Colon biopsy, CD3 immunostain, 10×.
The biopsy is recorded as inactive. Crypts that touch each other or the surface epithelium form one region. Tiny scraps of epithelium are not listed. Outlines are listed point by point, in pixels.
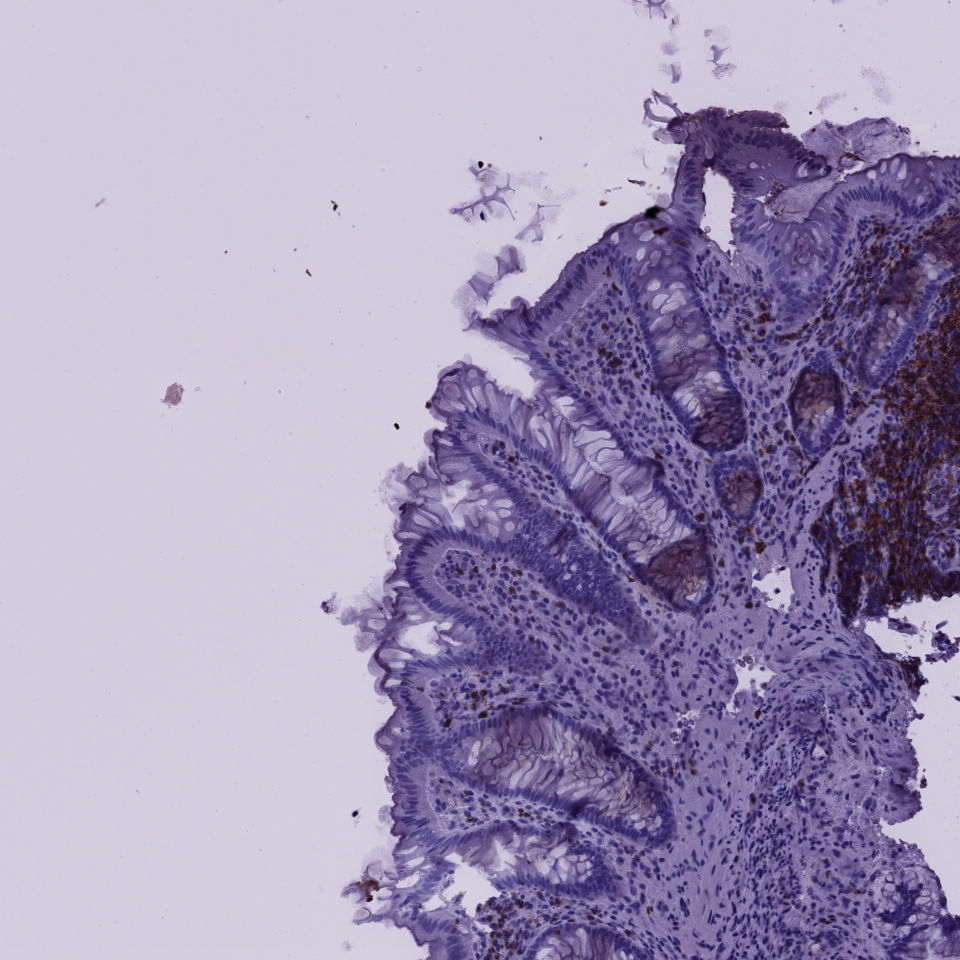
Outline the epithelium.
(959, 155) (897, 152) (844, 176) (841, 162) (785, 132) (786, 122) (775, 114) (718, 107) (681, 114) (667, 125) (683, 153) (664, 202) (610, 226) (535, 304) (516, 298) (473, 321) (483, 338) (528, 369) (534, 388) (525, 396) (463, 362) (441, 374) (428, 402) (440, 426) (424, 439) (427, 467) (403, 481) (406, 496) (393, 532) (399, 554) (381, 595) (350, 616) (360, 647) (372, 651) (376, 691) (393, 707) (375, 744) (388, 760) (395, 843) (390, 866) (371, 866) (350, 888) (359, 902) (381, 904) (365, 922) (406, 931) (426, 949) (420, 959) (475, 959) (470, 927) (447, 908) (429, 907) (461, 864) (498, 893) (540, 890) (595, 902) (626, 891) (607, 855) (564, 821) (448, 831) (428, 801) (430, 772) (494, 799) (543, 806) (647, 849) (664, 848) (678, 833) (663, 783) (568, 712) (544, 702) (451, 725) (438, 721) (425, 694) (429, 680) (455, 672) (540, 677) (553, 667) (544, 642) (493, 623) (438, 582) (437, 567) (453, 549) (512, 562) (634, 647) (656, 638) (602, 554) (489, 459) (477, 442) (481, 432) (545, 472) (634, 578) (674, 612) (699, 615) (716, 597) (706, 529) (669, 485) (663, 465) (639, 454) (554, 363) (548, 339) (604, 283) (617, 284) (657, 391) (691, 443) (715, 459) (710, 482) (732, 523) (749, 525) (765, 481) (757, 459) (739, 451) (749, 433) (745, 400) (695, 271) (708, 175) (732, 190) (733, 246) (763, 270) (778, 296) (780, 326) (792, 332) (821, 308) (856, 219) (875, 213) (901, 222) (930, 218) (959, 198)
(959, 216) (905, 257) (887, 279) (857, 349) (855, 375) (861, 386) (877, 389) (892, 376) (923, 331) (943, 285) (959, 274)
(825, 350) (819, 351) (801, 370) (788, 397) (792, 428) (802, 447) (812, 455) (820, 455) (830, 447) (844, 421) (842, 382)
(899, 861) (881, 879) (872, 907) (879, 946) (887, 959) (959, 959) (959, 915) (950, 911) (939, 876) (927, 866)
(523, 958) (656, 959) (618, 932) (580, 922) (547, 929) (531, 944)
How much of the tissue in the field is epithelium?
About 45%.